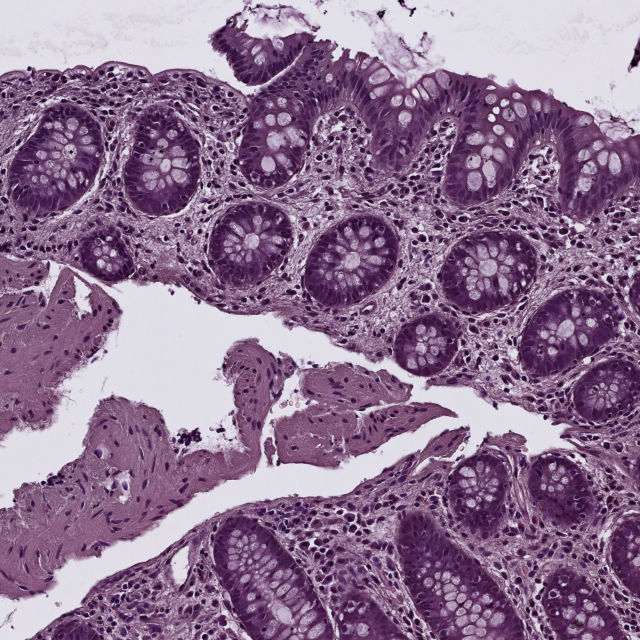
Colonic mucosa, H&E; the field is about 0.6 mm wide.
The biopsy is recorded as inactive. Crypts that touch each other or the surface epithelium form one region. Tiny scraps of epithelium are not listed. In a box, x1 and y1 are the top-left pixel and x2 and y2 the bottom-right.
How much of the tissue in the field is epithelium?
About 35%.
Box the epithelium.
x1=7 y1=103 x2=105 y2=217
x1=123 y1=104 x2=202 y2=216
x1=213 y1=24 x2=639 y2=221
x1=78 y1=225 x2=134 y2=285
x1=210 y1=201 x2=294 y2=287
x1=304 y1=213 x2=399 y2=310
x1=440 y1=231 x2=538 y2=314
x1=394 y1=314 x2=459 y2=378
x1=519 y1=288 x2=619 y2=378
x1=574 y1=359 x2=639 y2=422
x1=396 y1=511 x2=525 y2=639
x1=449 y1=454 x2=509 y2=539
x1=527 y1=454 x2=596 y2=528
x1=52 y1=620 x2=103 y2=639
x1=214 y1=516 x2=336 y2=639
x1=336 y1=589 x2=409 y2=639
x1=542 y1=567 x2=629 y2=639
x1=610 y1=517 x2=639 y2=599